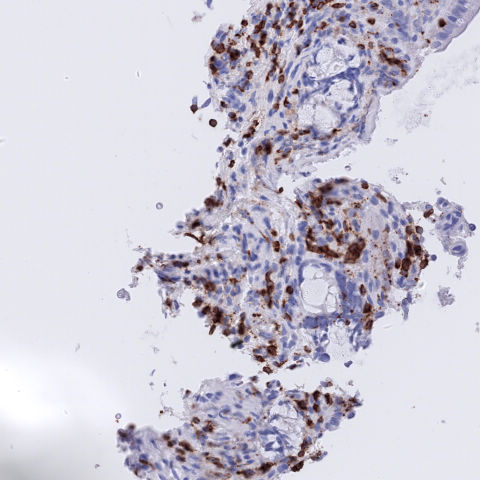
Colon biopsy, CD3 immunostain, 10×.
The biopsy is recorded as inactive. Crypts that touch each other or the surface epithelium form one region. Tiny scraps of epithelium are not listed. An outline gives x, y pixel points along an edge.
Epithelium:
332,44 320,46 305,62 293,90 292,115 300,130 318,141 330,141 343,132 365,97 365,85 352,59
479,0 451,1 446,12 430,29 430,47 434,53 445,51 452,41 467,29 479,13
300,262 285,289 285,319 308,331 354,322 363,304 357,283 327,262 316,258; excluding 323,280 327,283 327,287 322,302 320,304 314,304 309,307 305,300 302,284 305,281
Epithelium makes up about 10% of the tissue, in 3 regions, 1 cut by the border.